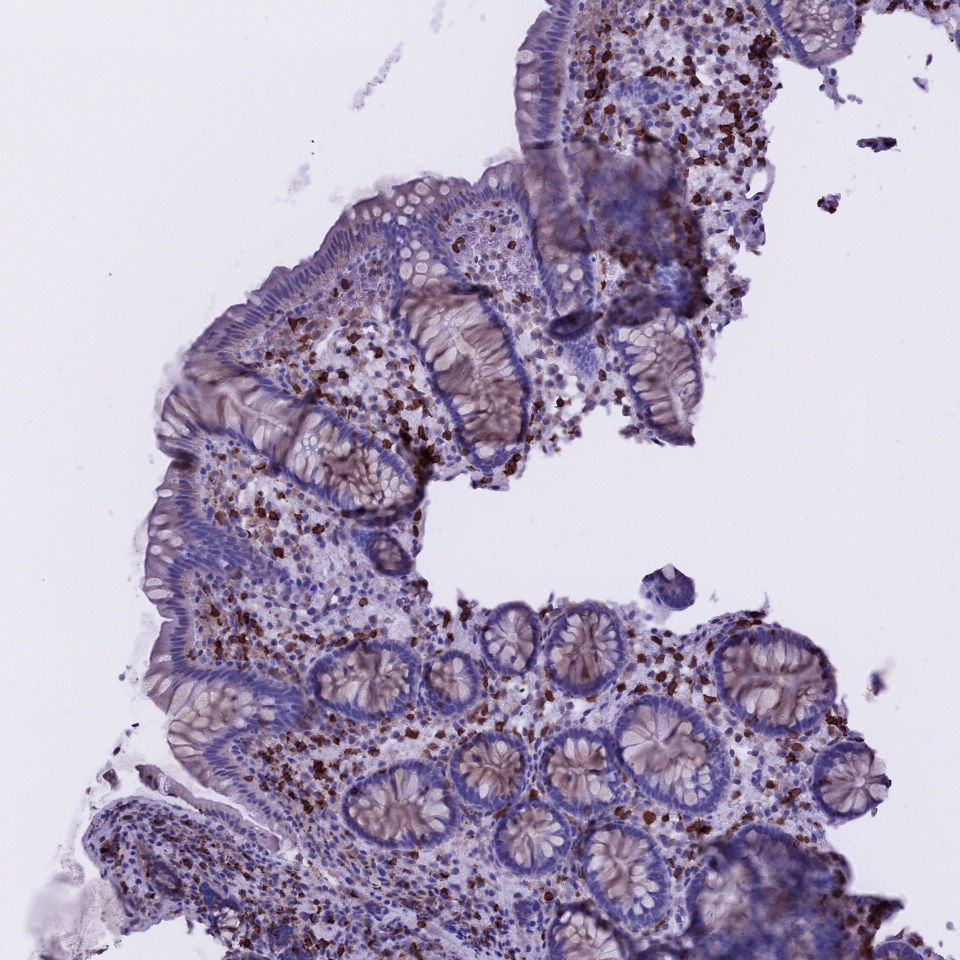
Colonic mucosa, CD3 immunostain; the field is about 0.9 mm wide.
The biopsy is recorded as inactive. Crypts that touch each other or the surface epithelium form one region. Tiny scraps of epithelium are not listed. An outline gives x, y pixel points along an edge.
Epithelium makes up about 45% of the tissue, in 18 regions, 5 cut by the border.
Epithelium:
582,0 543,0 547,7 519,47 513,79 518,157 487,167 474,182 461,176 417,177 344,209 317,250 293,267 277,266 244,302 228,307 184,356 183,382 158,412 154,437 170,460 146,517 140,586 162,620 142,693 168,718 166,741 177,764 198,786 228,801 197,793 154,763 138,765 137,778 151,793 181,803 273,857 296,852 299,836 231,748 243,738 265,743 304,732 314,716 303,692 240,666 199,661 193,582 203,575 246,577 286,589 293,576 248,539 204,515 200,471 206,440 235,442 344,517 369,523 371,530 354,532 357,547 379,574 407,576 412,556 383,528 415,515 425,498 419,480 377,437 280,386 241,355 282,311 380,249 388,257 390,317 450,417 459,451 479,472 500,469 531,424 534,383 511,327 485,288 462,269 450,243 461,219 492,208 516,209 526,225 554,317 548,333 556,357 585,382 601,375 604,354 594,333 594,231 562,164 559,139 570,41
755,0 807,70 831,67 857,45 862,22 853,0
642,291 614,307 608,334 648,427 670,444 692,446 704,390 693,331 679,302
509,602 498,607 482,626 479,642 495,670 520,677 537,663 540,624 528,605
596,602 567,609 542,653 547,677 575,697 592,696 621,673 629,655 616,613
647,577 646,585 648,589 654,593 655,599 666,608 680,610 693,604 693,580 678,570 666,568
735,634 715,652 713,669 719,696 745,725 768,737 797,737 831,711 837,686 817,646 787,629
419,657 394,640 350,643 315,664 309,689 319,704 346,716 394,722 416,697
344,797 342,816 347,825 384,849 437,847 460,826 457,801 437,768 417,759 372,773
465,651 431,651 427,657 423,685 427,700 437,713 462,714 481,695 481,672
483,732 454,752 450,760 454,786 471,804 501,812 493,844 508,870 525,878 546,877 568,852 570,827 551,805 536,796 523,797 528,769 525,745 502,731
729,751 691,701 647,695 622,711 612,739 584,727 560,733 542,752 539,768 552,802 580,817 620,803 623,774 649,799 704,815 728,796
863,741 841,743 825,751 814,767 814,801 833,819 856,819 885,801 890,782 883,762
204,880 199,885 199,893 209,922 224,947 231,948 239,940 245,927 245,914 239,901 229,894 225,886
590,828 578,850 577,874 601,910 638,928 657,924 669,903 670,883 653,837 623,823
686,892 678,959 925,959 904,941 860,956 834,900 838,880 777,826 752,823 714,842
269,929 267,939 278,959 309,959 289,928 276,924
556,909 547,935 550,959 631,959 629,936 585,901 564,903